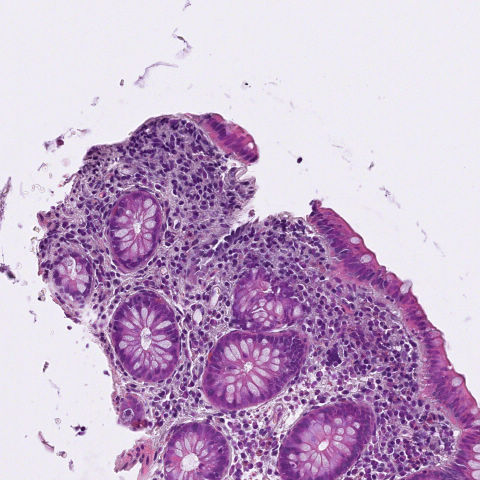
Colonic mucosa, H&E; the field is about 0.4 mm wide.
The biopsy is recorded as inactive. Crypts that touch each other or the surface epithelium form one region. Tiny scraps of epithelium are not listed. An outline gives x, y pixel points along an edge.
Epithelium makes up about 35% of the tissue, in 8 regions, 3 cut by the border.
Epithelium:
194,117 216,144 241,162 250,165 259,159 259,148 253,137 239,125 215,112
64,249 50,266 52,281 58,292 76,303 85,302 95,285 94,266 81,252
144,190 122,197 107,223 113,257 128,270 143,266 155,254 165,227 159,200
314,199 310,203 310,223 338,269 348,280 385,297 401,313 422,354 423,389 459,432 456,450 442,466 403,479 479,479 479,406 464,377 448,358 443,334 428,318 410,281 380,264 363,238 337,212
143,291 117,309 110,324 115,353 133,377 158,383 178,366 182,341 169,305 158,295
260,264 251,265 237,282 231,315 238,328 217,343 205,366 205,395 228,411 277,396 308,355 308,341 294,328 308,311 303,298
226,437 200,421 177,425 163,454 164,478 222,479 231,460
371,410 362,403 344,401 307,413 281,446 278,468 282,478 341,477 369,442 375,424